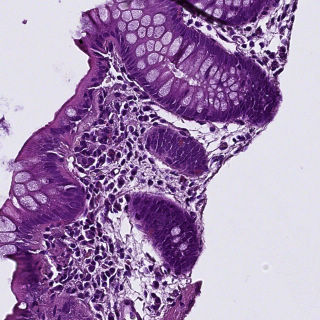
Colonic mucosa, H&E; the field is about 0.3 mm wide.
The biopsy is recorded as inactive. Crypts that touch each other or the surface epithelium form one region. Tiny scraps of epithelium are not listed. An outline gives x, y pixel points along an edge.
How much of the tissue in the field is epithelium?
About 50%.
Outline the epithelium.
(279, 0) (110, 0) (84, 14) (78, 46) (87, 56) (88, 71) (54, 118) (21, 149) (0, 209) (0, 220) (11, 225) (0, 249) (15, 264) (11, 289) (16, 303) (5, 319) (36, 319) (47, 288) (40, 253) (43, 232) (75, 220) (85, 206) (86, 194) (69, 170) (69, 155) (94, 109) (110, 67) (108, 54) (116, 51) (130, 76) (176, 116) (259, 127) (277, 113) (282, 98) (278, 88) (252, 60) (189, 26) (181, 7) (219, 27) (238, 27) (273, 9)
(146, 135) (147, 151) (171, 168) (195, 177) (209, 169) (210, 161) (205, 148) (187, 133) (177, 132) (169, 127) (156, 127)
(131, 195) (128, 213) (163, 262) (177, 274) (190, 271) (203, 247) (194, 219) (161, 195) (147, 192)
(48, 312) (54, 319) (95, 319) (87, 308) (72, 297) (56, 299)